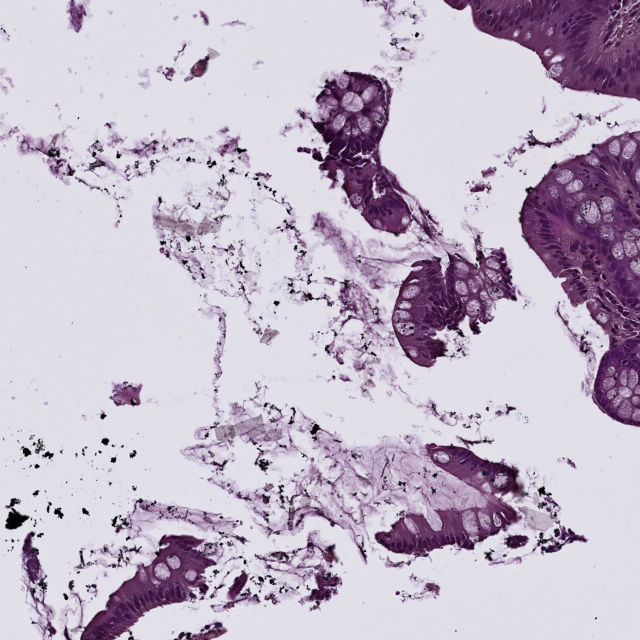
Colon biopsy, H&E, 10×.
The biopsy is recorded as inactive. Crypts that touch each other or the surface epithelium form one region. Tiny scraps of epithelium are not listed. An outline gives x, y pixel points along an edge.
Epithelium:
344,73 316,100 318,118 314,126 328,145 320,168 333,183 341,174 351,206 371,227 400,235 411,227 411,207 402,197 384,199 373,190 377,171 373,161 379,158 390,98 377,78
443,0 468,8 479,30 533,51 562,86 639,101 639,34 614,47 603,38 615,0
503,248 494,248 487,255 476,242 473,261 458,253 451,255 445,266 435,257 412,264 412,271 400,285 391,317 394,334 411,361 429,367 447,350 439,338 440,331 463,337 460,325 467,320 471,332 479,335 481,326 493,320 491,308 497,300 517,299 513,272
639,130 611,137 555,165 521,210 530,248 561,280 571,304 585,306 610,337 625,333 627,318 586,284 554,229 562,227 591,243 620,301 639,312
639,335 613,347 603,357 593,388 595,400 602,411 620,423 637,428
513,471 465,447 429,445 426,452 430,460 473,488 482,502 466,508 438,508 434,512 436,522 422,512 406,513 377,535 378,542 401,555 419,555 447,546 472,549 512,523 513,508 508,497 516,481
199,539 189,535 166,538 154,560 141,565 111,596 81,639 115,639 147,612 193,596 210,565
Epithelium makes up about 35% of the tissue, in 7 regions, 4 cut by the border.